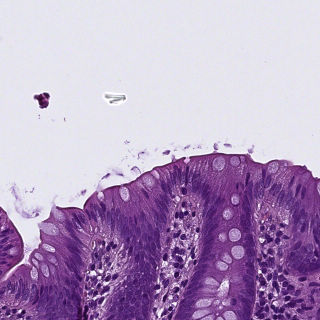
Colonic mucosa, H&E; the field is about 0.3 mm wide.
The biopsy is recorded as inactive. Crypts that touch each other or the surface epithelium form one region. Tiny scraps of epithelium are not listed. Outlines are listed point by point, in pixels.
Epithelium:
(319, 177) (285, 160) (256, 162) (246, 154) (176, 159) (98, 190) (81, 207) (57, 207) (40, 224) (39, 244) (29, 256) (0, 207) (0, 308) (23, 309) (27, 319) (82, 319) (90, 251) (109, 238) (118, 244) (122, 273) (103, 319) (151, 319) (177, 199) (189, 198) (201, 214) (198, 260) (174, 319) (253, 319) (255, 212) (272, 209) (287, 222) (285, 264) (292, 273) (319, 272)
Epithelium makes up about 70% of the tissue, in 1 region, 1 cut by the border.